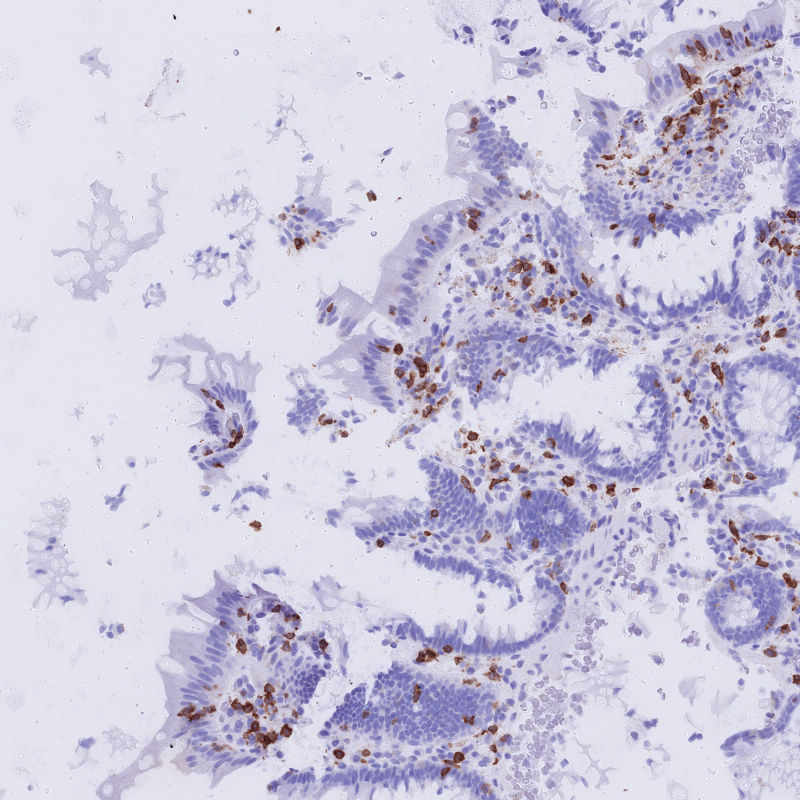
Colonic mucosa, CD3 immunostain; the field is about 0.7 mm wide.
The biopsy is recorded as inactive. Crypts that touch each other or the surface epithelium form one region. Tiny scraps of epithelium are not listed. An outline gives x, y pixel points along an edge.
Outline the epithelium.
470,99 451,104 445,115 445,172 450,178 466,181 465,194 437,205 410,224 402,240 382,260 370,301 340,283 334,292 324,292 315,304 317,324 329,327 337,323 335,334 340,341 317,363 319,369 328,365 332,370 323,377 340,380 346,397 364,400 391,414 399,408 392,363 401,343 389,334 378,335 372,321 362,333 354,329 376,312 393,323 398,333 408,336 425,319 431,300 430,279 441,259 463,240 478,235 518,195 515,181 508,174 510,168 524,167 532,182 537,181 540,164 527,147 507,130 497,130 491,116
437,20 438,24 444,31 447,31 448,35 457,41 462,38 462,43 464,45 474,44 474,34 477,31 477,28 474,25 470,25 465,22 462,23 459,27 461,30 461,32 459,33 457,29 449,29 444,23 440,23
547,57 542,53 541,48 534,45 521,49 516,57 511,58 502,57 495,47 490,46 489,51 492,59 492,81 494,84 501,78 509,78 501,73 501,69 506,63 516,67 515,75 511,79 516,77 530,78 536,74 544,75 545,60
496,17 491,22 491,24 497,30 495,39 501,41 505,45 508,45 511,42 510,33 516,28 518,20 514,19 510,21 507,18
536,0 546,18 585,36 593,45 601,42 609,30 622,25 622,30 615,34 618,39 611,47 603,49 606,53 615,50 624,61 636,58 632,63 635,72 645,81 646,101 642,109 650,114 659,113 689,93 709,69 771,48 785,36 787,0 763,2 740,20 703,29 682,29 669,34 647,51 634,44 653,33 653,17 661,10 662,19 674,23 675,8 689,0 663,0 658,5 650,1 638,3 639,7 648,8 647,17 642,17 639,23 634,20 630,28 624,20 608,21 609,6 595,11 602,0
583,96 578,110 582,125 577,132 578,137 585,137 589,143 582,152 583,168 579,174 584,187 578,198 583,211 572,217 560,204 550,210 546,219 546,231 560,252 563,270 572,286 593,305 630,319 647,331 661,331 680,319 709,310 717,311 734,322 744,322 768,310 776,295 777,256 759,239 753,241 752,250 746,255 745,229 733,237 733,256 728,264 730,280 727,283 721,269 716,268 710,274 710,283 704,275 700,278 703,292 698,289 693,293 688,289 680,291 675,286 667,304 662,290 653,293 642,284 630,287 627,278 630,272 627,269 616,277 613,291 606,292 607,282 598,278 605,271 605,265 601,263 595,267 589,262 594,257 595,236 603,240 611,238 617,246 627,235 628,246 641,249 648,237 656,239 664,231 677,238 682,233 688,237 696,236 699,227 714,227 716,219 725,211 720,204 702,210 672,205 647,212 627,208 622,190 606,175 607,162 615,150 616,125 623,109 608,97
230,253 222,251 218,246 214,247 212,245 197,251 191,264 195,277 199,275 207,279 217,277 222,271 217,266 217,261 222,259 229,263
298,175 296,177 296,196 293,201 297,215 330,236 336,236 342,227 352,226 355,223 353,219 345,217 328,219 332,212 332,200 320,193 322,180 327,175 323,173 322,166 318,167 312,176
799,140 790,147 785,170 783,196 787,205 799,208
799,246 792,255 786,277 787,286 799,307
194,338 191,341 191,350 206,354 203,359 205,377 199,383 190,382 188,372 182,376 185,389 194,395 202,407 193,413 200,417 194,427 223,444 232,431 228,424 231,412 236,413 241,425 241,438 237,442 196,462 197,467 203,472 204,483 208,486 216,486 220,481 229,480 227,473 229,467 239,461 253,442 260,421 248,394 255,391 255,379 262,365 258,361 251,362 249,351 241,358 237,358 230,352 218,353 203,338
300,364 286,376 295,389 295,394 288,400 293,406 286,413 286,419 290,426 305,432 320,420 329,397 324,388 308,379 309,371
454,377 477,409 480,404 508,399 518,375 530,376 542,367 540,376 534,379 543,384 545,376 553,377 553,367 561,372 579,363 581,357 573,347 516,322 495,320 471,326 458,342
675,411 660,370 647,364 634,372 641,397 634,407 633,418 640,423 637,427 632,421 627,424 632,436 628,446 633,452 630,456 614,443 601,448 604,440 594,426 583,431 577,440 578,432 565,416 554,421 531,420 524,415 515,424 514,432 525,442 576,462 589,474 619,485 642,488 667,477 666,461 673,440
592,343 584,348 587,353 587,368 594,378 599,379 602,371 606,372 613,364 623,361 624,355 615,348
753,353 726,368 721,401 735,452 749,481 721,494 715,511 734,534 782,536 799,545 799,522 793,523 790,515 777,518 750,502 731,504 733,498 763,497 772,502 776,496 769,490 787,482 789,468 776,466 773,459 791,444 795,448 792,462 799,460 799,357 784,352; excluding 748,393 759,392 762,396 761,410 767,419 766,428 758,430 753,429 749,425 744,426 739,423 737,416 746,409 751,411 755,406 753,399 747,395
65,498 60,500 54,498 51,501 41,503 42,506 46,504 52,505 56,510 55,513 51,515 47,514 44,518 35,521 41,526 47,527 49,530 48,533 34,529 24,533 30,540 37,539 44,543 41,549 36,549 32,544 27,545 29,558 25,563 28,566 28,575 31,575 38,582 41,582 43,576 48,578 48,581 42,584 43,589 32,602 33,607 38,605 44,593 48,594 48,607 54,598 57,598 63,606 73,601 83,605 88,600 83,588 76,585 69,586 63,581 64,576 74,579 79,575 76,571 70,571 68,569 73,561 68,561 65,558 68,550 65,544 60,543 60,535 63,530 63,512 69,510 69,501
325,513 325,524 334,528 344,520 350,508 356,507 367,514 366,521 351,518 347,521 354,535 363,542 421,530 444,531 450,535 466,534 482,543 496,540 514,557 524,551 549,555 565,551 579,543 590,528 584,511 561,490 529,489 507,507 495,508 479,497 468,478 430,456 418,461 419,469 427,478 426,501 418,497 403,500 395,495 350,498 342,501 339,508 333,507
219,572 213,574 214,583 205,594 190,597 188,604 178,610 202,623 204,629 174,629 170,633 166,656 181,666 182,671 158,668 168,715 139,756 151,761 150,770 158,769 169,749 174,754 171,762 177,771 184,775 206,774 212,789 225,776 259,761 255,756 235,750 222,738 218,703 236,671 238,660 234,651 251,610 259,602 280,603 277,594 257,583 241,591 236,582
568,598 563,587 551,577 536,574 530,601 534,604 534,630 526,632 522,638 516,637 512,625 504,632 498,628 496,635 491,636 484,618 473,627 475,635 469,642 465,640 468,622 464,619 455,626 446,621 438,622 427,634 412,616 405,613 380,616 368,625 367,631 374,634 385,630 384,634 392,639 445,656 500,660 529,650 550,636 566,615
411,555 411,561 418,568 423,567 428,571 448,575 457,580 470,576 470,587 474,590 481,582 488,583 490,587 505,588 510,592 507,602 509,610 524,601 520,582 508,572 493,567 481,567 468,559 454,555 431,554 419,549
768,571 734,573 721,579 706,595 704,615 721,638 748,645 766,637 781,619 784,589
502,799 479,771 456,763 429,760 405,765 349,766 325,772 319,777 312,769 291,768 266,787 267,793 275,795 276,799 320,799 333,789 345,792 345,799 374,799 374,794 384,789 393,797 400,786 410,795 416,789 423,792 436,783 437,795 445,790 459,790 450,799
293,655 279,662 278,685 290,708 302,717 305,714 304,706 309,706 311,700 318,697 316,690 319,683 328,676 328,671 318,661 306,655
329,723 377,745 451,744 493,723 501,701 483,683 393,661 373,676 371,686 362,681 349,691
799,692 785,700 773,694 764,725 734,733 721,746 723,755 733,759 729,769 738,799 760,799 765,788 772,790 772,773 788,789 793,787 799,799
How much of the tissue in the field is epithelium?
About 50%.